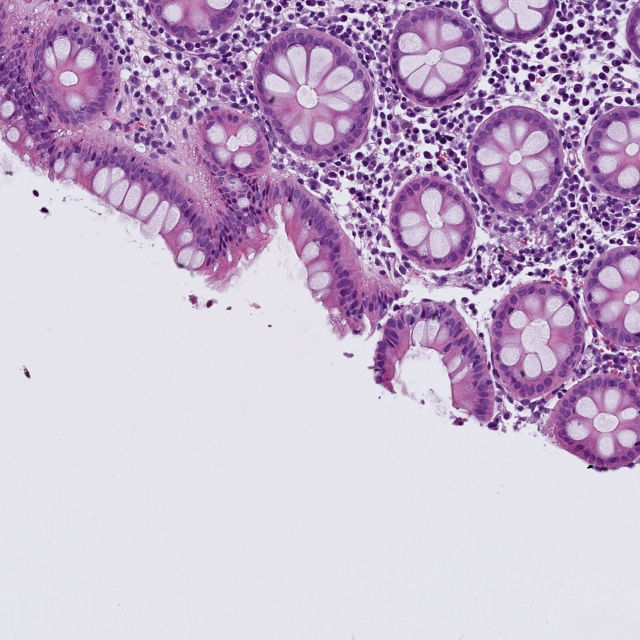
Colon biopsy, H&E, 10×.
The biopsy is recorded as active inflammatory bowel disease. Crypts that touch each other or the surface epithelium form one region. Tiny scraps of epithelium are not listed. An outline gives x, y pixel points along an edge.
Epithelium makes up about 55% of the tissue, in 12 regions, 7 cut by the border.
Epithelium:
0,0 0,134 21,161 82,187 143,226 163,210 158,234 174,261 215,281 265,249 279,216 306,268 309,290 335,329 382,331 373,360 377,383 392,386 422,325 420,344 434,350 447,370 453,406 480,423 492,416 486,352 462,315 442,300 400,308 403,291 367,275 327,210 272,170 258,122 223,109 199,124 196,169 203,193 178,171 98,128 110,115 120,74 86,25 27,15 14,0
149,0 156,19 168,31 186,40 214,35 227,29 236,20 241,1
282,34 254,68 257,96 279,138 316,161 354,150 372,114 369,78 346,48 325,35
425,7 397,25 390,64 407,96 426,106 453,101 476,82 484,53 477,34 463,18 452,11; excluding 440,53 437,62 431,64 423,63 407,75 402,73 401,60 403,58 425,56 431,51 438,51
513,106 496,113 478,131 469,150 469,170 478,191 493,205 523,216 551,198 563,173 564,155 556,130 545,116
475,0 485,25 498,35 515,42 524,42 539,36 551,23 557,5 556,0 546,0 544,5 535,6 533,9 541,18 535,26 525,29 520,26 518,14 510,7 510,0
619,108 591,130 585,162 603,190 630,198 639,195 639,108
639,3 635,6 632,13 629,16 626,25 626,39 638,58 639,58
413,179 392,203 393,239 404,254 427,269 454,268 465,258 476,234 472,211 451,184 436,177; excluding 430,192 436,192 440,197 439,208 437,211 437,214 442,222 440,227 433,227 428,220 428,212 424,205 424,197
612,250 595,265 584,298 604,337 632,348 639,346 639,248
555,284 521,284 503,299 490,331 494,361 508,389 520,398 540,396 565,381 585,345 580,309; excluding 533,323 545,321 548,326 548,337 542,345 555,359 554,366 549,370 544,368 540,355 536,351 527,350 523,344 523,333
592,376 557,405 550,420 562,448 582,460 616,469 639,456 639,392 619,376